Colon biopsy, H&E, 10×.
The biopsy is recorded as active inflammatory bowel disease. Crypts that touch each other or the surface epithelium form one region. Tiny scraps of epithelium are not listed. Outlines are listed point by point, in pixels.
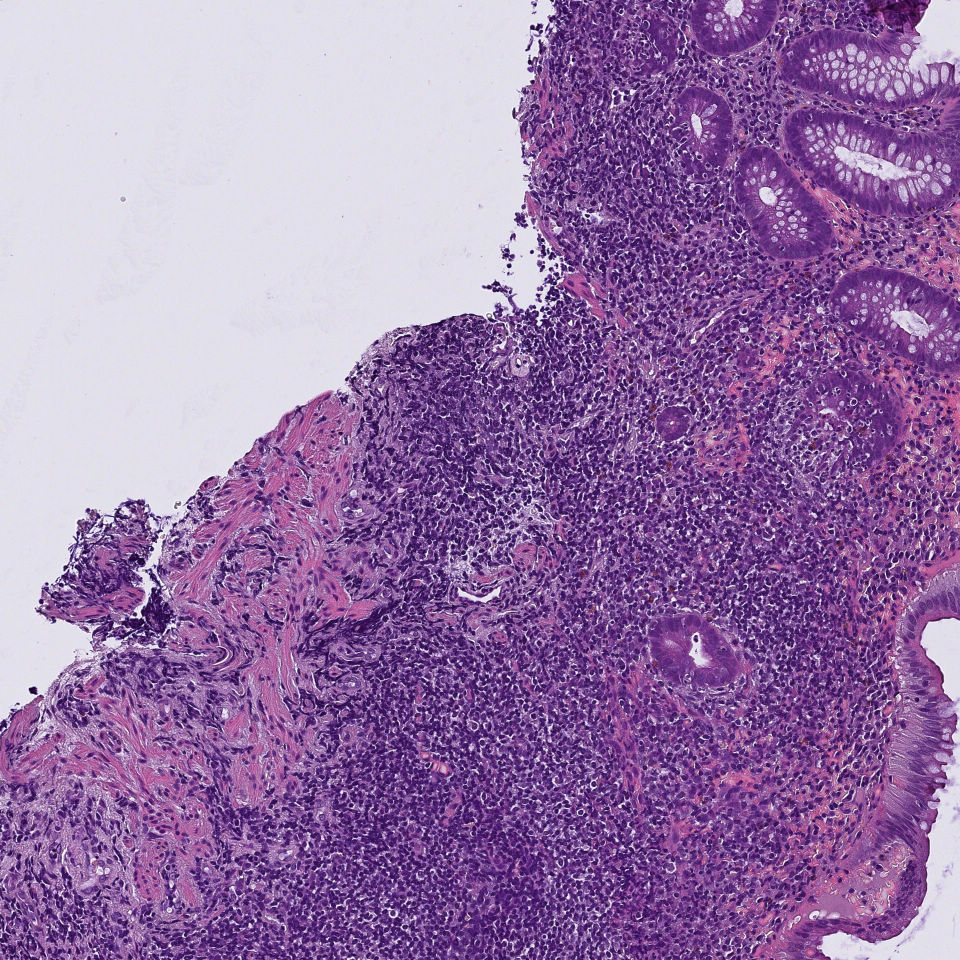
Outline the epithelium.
635,9 620,33 625,66 637,74 668,68 677,54 675,29 649,9
694,87 674,103 672,131 680,144 685,171 709,176 729,157 734,121 722,97 711,90
691,28 708,52 720,57 736,54 768,34 778,15 779,0 696,0
873,0 885,24 880,36 810,34 781,53 783,78 811,93 885,111 942,104 938,129 904,132 811,107 789,118 784,137 817,185 872,214 915,219 943,209 959,191 959,68 942,61 911,69 917,26 931,0
749,148 738,162 734,190 763,250 789,261 825,253 834,240 827,207 775,152
904,400 865,373 832,372 788,404 775,427 774,445 799,469 835,476 862,473 905,435
838,284 831,307 844,325 889,353 937,373 959,375 956,299 909,273 873,266 851,272
684,408 672,406 659,415 656,428 664,440 668,442 677,440 687,432 691,421
653,626 649,637 654,663 671,684 721,687 740,672 740,661 725,637 693,613 666,616
959,572 935,583 906,612 899,627 888,633 889,649 897,665 895,689 906,711 901,726 907,739 893,755 895,766 883,802 857,836 845,861 857,869 894,844 906,846 910,859 900,868 881,911 865,918 831,916 795,923 776,943 766,946 769,959 831,959 822,946 825,937 837,933 871,943 889,940 910,924 923,904 928,889 929,835 939,813 937,793 948,782 947,766 955,747 958,716 944,690 943,674 928,656 922,640 929,623 959,621
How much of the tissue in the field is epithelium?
About 15%.